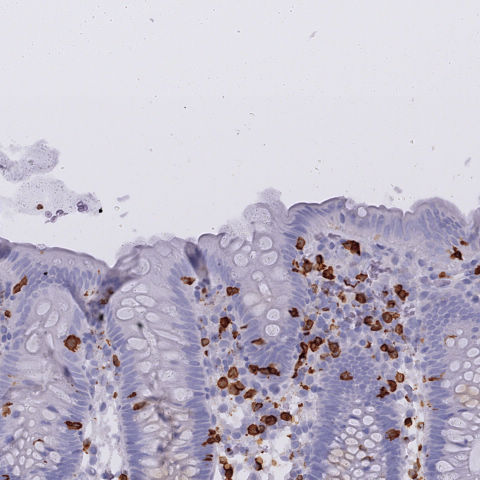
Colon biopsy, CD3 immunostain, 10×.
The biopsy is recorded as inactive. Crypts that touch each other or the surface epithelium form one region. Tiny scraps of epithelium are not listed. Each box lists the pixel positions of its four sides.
Epithelium:
left=0, top=195, right=479, bottom=479
left=303, top=341, right=407, bottom=479
left=407, top=290, right=479, bottom=479
Epithelium makes up about 65% of the tissue, in 3 regions, 3 cut by the border.